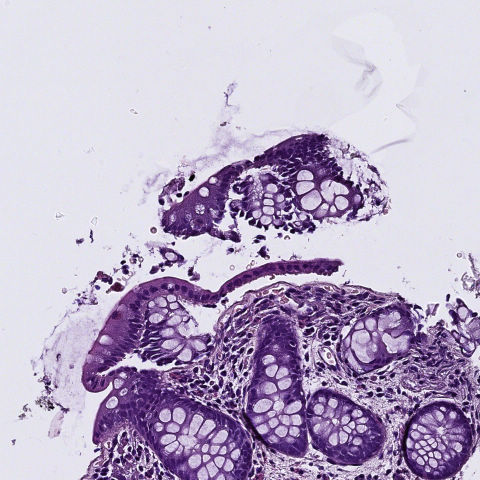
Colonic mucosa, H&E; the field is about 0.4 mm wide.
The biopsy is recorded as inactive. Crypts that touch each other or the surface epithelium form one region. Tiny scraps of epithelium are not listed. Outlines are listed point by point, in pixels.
Epithelium makes up about 50% of the tissue, in 6 regions, 3 cut by the border.
Epithelium:
365,200 324,136 312,133 223,167 167,210 161,224 179,237 208,234 239,242 237,214 261,229 308,233 315,220 355,215
341,263 325,259 270,262 242,271 215,291 176,277 162,277 130,291 105,322 82,368 81,381 88,391 107,392 93,423 93,443 99,445 123,429 134,429 179,479 247,479 253,450 239,423 180,395 156,369 118,364 131,353 162,366 191,364 208,352 213,339 208,333 188,333 192,317 184,303 211,306 260,277 327,276
268,317 252,359 244,414 255,439 293,458 310,448 345,466 374,458 387,436 380,418 335,389 306,394 298,336 286,319
410,311 391,304 360,316 338,345 341,361 367,373 408,356 418,341
461,304 455,306 450,314 456,328 460,352 470,356 479,346 479,315
453,403 436,401 420,408 401,433 401,455 409,469 422,479 450,478 471,455 475,429